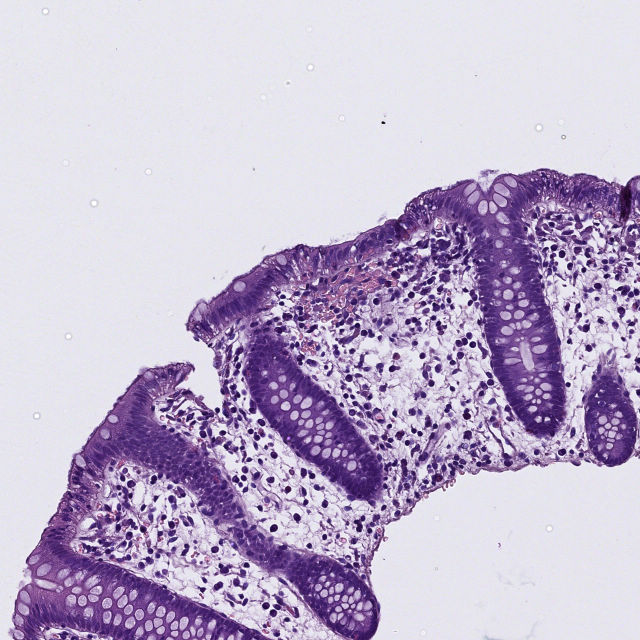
Colonic mucosa, H&E; the field is about 0.6 mm wide.
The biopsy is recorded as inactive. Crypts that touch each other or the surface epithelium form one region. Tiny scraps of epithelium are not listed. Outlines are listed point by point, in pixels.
Epithelium:
639,175 620,185 592,175 540,169 505,173 488,186 468,179 428,191 400,217 352,240 326,246 301,244 266,257 217,297 199,303 189,316 188,329 198,338 211,338 258,314 284,286 308,284 378,258 437,221 457,222 472,239 493,371 526,430 540,439 552,438 568,413 562,345 528,244 526,214 535,205 555,204 604,213 615,221 639,217
12,616 14,639 43,639 53,628 116,639 272,639 151,580 72,549 82,520 98,503 106,469 121,459 181,483 197,498 202,515 229,533 243,555 264,572 286,579 319,620 340,636 371,639 381,609 371,588 327,556 277,544 261,531 217,462 157,419 156,404 195,370 189,362 172,362 137,377 83,447 80,463 71,464 58,510 28,557 30,581 17,595
256,334 249,343 245,378 252,400 270,427 350,497 376,501 384,479 375,453 334,398 292,359 284,343 271,334
610,370 596,379 586,398 584,425 588,447 598,461 625,463 635,448 639,424 623,380
Epithelium makes up about 40% of the tissue, in 4 regions, 3 cut by the border.